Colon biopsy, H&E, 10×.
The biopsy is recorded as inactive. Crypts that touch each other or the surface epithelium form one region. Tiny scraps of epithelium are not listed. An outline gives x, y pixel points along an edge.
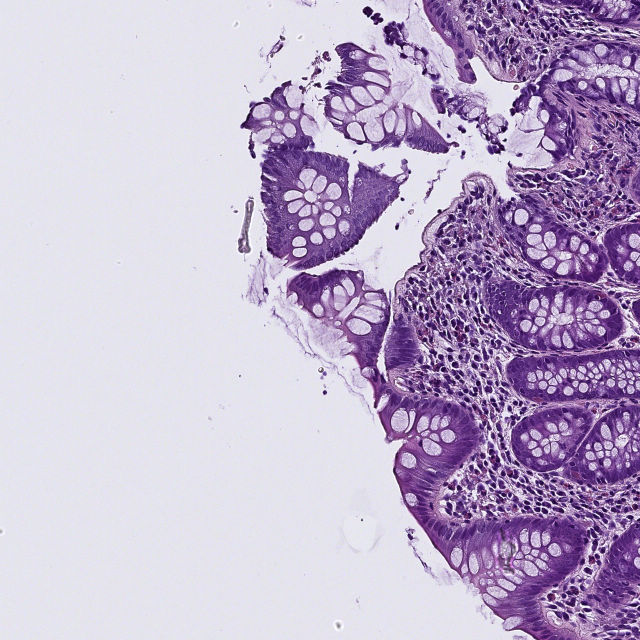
Epithelium:
283,81 248,103 239,127 249,131 252,159 255,144 265,146 259,167 266,245 300,272 287,285 288,297 351,347 347,354 372,389 386,434 402,442 394,459 402,499 447,564 481,593 492,615 533,639 587,639 557,623 545,607 545,594 576,569 585,553 585,529 570,519 534,516 463,525 444,514 443,486 481,439 474,419 455,403 402,392 379,369 381,351 389,374 410,369 420,352 412,327 392,312 384,291 349,269 307,272 353,248 393,195 389,178 361,165 350,180 346,159 309,150 313,135 305,125 314,126 315,117 304,100 290,102 294,84
354,42 337,49 340,72 324,99 324,115 343,133 358,122 362,111 382,104 391,93 388,72 376,68 374,55
379,117 382,136 372,143 377,148 398,147 404,143 432,154 441,154 448,150 447,141 408,104 389,103 386,111
386,25 383,29 383,42 397,51 400,61 420,67 422,75 428,77 435,84 430,91 430,96 438,113 449,117 456,115 463,121 474,123 487,143 486,150 490,155 500,155 505,152 506,146 499,135 508,130 509,123 502,116 495,117 488,114 484,94 465,92 459,88 450,92 438,85 437,82 442,76 438,71 431,72 429,70 429,50 408,40 409,34 403,22 393,21
422,0 423,10 433,29 453,51 458,78 468,85 473,84 477,77 470,61 475,56 476,49 452,1
639,45 601,39 572,44 537,83 521,92 513,110 525,113 537,101 535,117 542,138 551,144 545,150 553,160 560,161 577,142 571,102 620,106 639,116
538,0 578,8 610,27 632,28 639,23 639,0
498,209 500,228 523,259 545,275 591,283 610,265 621,279 639,285 639,221 614,228 599,244 562,224 534,195
487,283 483,300 509,337 528,349 553,353 518,357 507,367 518,394 541,403 632,402 596,421 577,407 536,412 512,432 517,459 539,473 560,470 581,485 612,485 639,472 639,348 576,354 621,334 625,324 618,306 591,289 535,288 499,278
639,520 612,545 590,598 603,610 625,604 639,584
Epithelium makes up about 55% of the tissue, in 10 regions, 7 cut by the border.